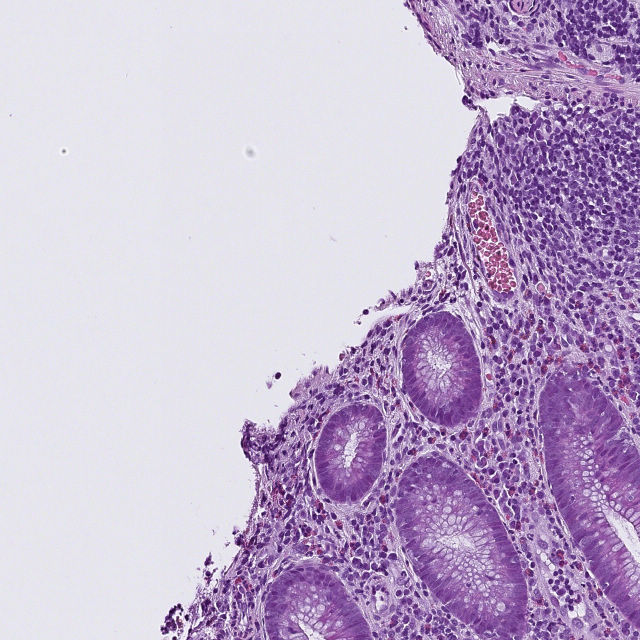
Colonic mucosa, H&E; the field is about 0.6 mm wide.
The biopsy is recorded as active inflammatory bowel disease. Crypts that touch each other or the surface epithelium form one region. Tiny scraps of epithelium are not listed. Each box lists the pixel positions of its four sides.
Epithelium:
left=400, top=312, right=483, bottom=428
left=539, top=367, right=639, bottom=629
left=315, top=403, right=388, bottom=504
left=395, top=455, right=529, bottom=639
left=264, top=562, right=372, bottom=639
Epithelium makes up about 25% of the tissue, in 5 regions, 3 cut by the border.